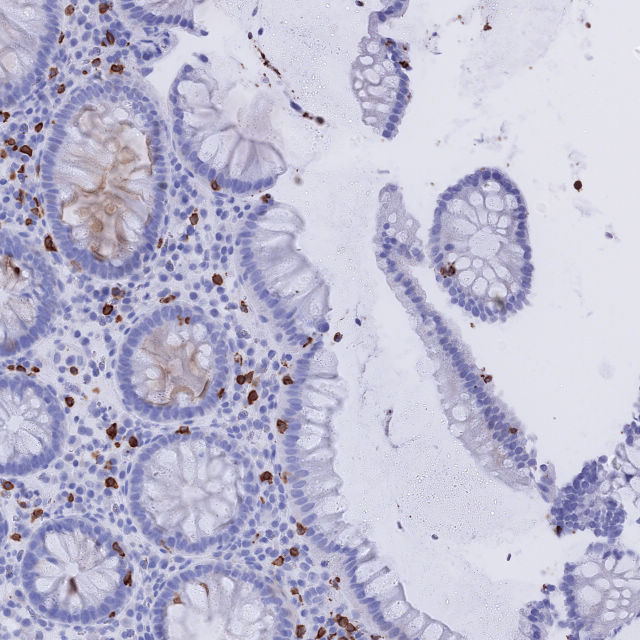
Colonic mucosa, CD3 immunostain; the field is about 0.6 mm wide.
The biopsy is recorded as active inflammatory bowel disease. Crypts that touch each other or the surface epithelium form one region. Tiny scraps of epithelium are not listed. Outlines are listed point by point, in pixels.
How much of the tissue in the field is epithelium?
About 60%.
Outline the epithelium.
63,0 0,0 0,112 17,108 46,77 63,33
112,71 74,89 54,115 40,188 51,233 73,268 103,281 137,281 168,207 166,122 151,84
116,0 123,17 133,26 182,30 199,38 209,33 194,14 211,0
187,64 168,96 182,158 216,190 248,196 274,187 287,169 281,152 269,142 249,138 233,125 223,125 214,101 215,87 198,67
410,0 379,0 381,7 367,17 366,34 358,44 349,72 349,86 360,108 360,120 385,141 397,136 412,90 407,46 384,35 381,27 403,18
9,231 0,232 0,358 49,335 59,299 58,277 42,250
266,195 238,228 235,263 260,319 276,342 296,355 283,380 276,430 297,529 331,561 352,603 385,639 468,639 408,601 403,583 390,578 390,566 377,567 380,553 369,538 370,523 343,516 349,502 334,468 333,419 345,399 333,388 341,377 331,349 332,289 296,246 299,232 282,227 289,205
389,182 377,195 375,262 437,365 433,377 447,428 455,429 455,440 506,487 536,491 550,506 555,536 588,530 596,538 580,559 563,566 560,626 568,639 614,639 639,620 639,554 621,543 628,512 620,493 626,489 639,526 639,410 609,465 608,456 599,455 559,488 553,465 538,462 520,419 413,274 414,267 428,266 450,304 472,320 494,324 517,315 529,303 536,270 523,192 495,167 467,174 436,200 424,240 400,186
10,376 0,379 0,474 26,476 59,456 66,417 51,387
188,304 165,305 147,314 131,330 117,359 116,377 125,400 139,415 158,423 206,416 223,399 231,379 227,336
200,429 159,437 139,455 129,481 129,507 143,534 185,554 235,540 259,494 255,466 238,443
50,522 34,534 23,560 29,601 61,623 91,624 111,617 133,589 128,554 97,523 80,518
153,606 153,628 158,639 179,639 171,633 172,606 181,607 177,622 185,628 191,612 203,614 209,623 216,616 231,626 234,614 246,605 259,609 255,621 260,629 256,639 294,639 296,616 289,601 261,575 228,563 210,562 178,573 167,582
549,597 532,599 519,610 514,639 548,639 550,630 555,626 558,617 556,607